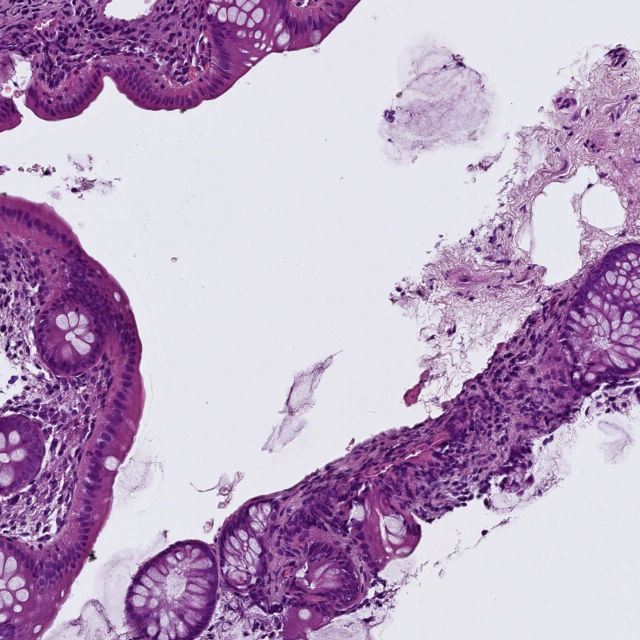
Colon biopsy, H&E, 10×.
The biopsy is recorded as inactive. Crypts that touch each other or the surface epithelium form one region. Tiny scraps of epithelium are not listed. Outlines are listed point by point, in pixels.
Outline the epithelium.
0,93 0,133 15,128 21,122 23,116 14,99
362,0 324,0 311,7 289,0 198,0 212,51 208,68 191,83 171,86 142,65 113,57 72,79 32,80 22,92 23,104 44,120 66,120 96,100 107,77 143,109 193,109 226,93 268,55 320,44
0,193 0,230 41,248 53,267 53,294 33,331 37,354 63,375 87,370 102,357 111,360 114,371 109,400 85,446 68,527 41,549 0,535 0,639 39,639 109,517 114,482 146,399 143,346 127,295 69,225 44,204
637,241 613,248 585,273 553,336 547,361 571,396 583,398 639,370
21,415 0,418 0,496 24,487 38,472 46,452 37,423
273,495 257,496 226,521 214,547 186,539 148,560 124,600 125,623 138,639 196,639 213,617 221,583 238,597 253,592 272,566 272,545 285,512
397,473 378,477 356,499 359,513 347,520 358,553 377,581 392,561 408,558 422,537 409,511 409,487
328,537 314,536 294,544 282,557 276,577 289,596 283,639 311,639 312,633 341,615 362,595 362,583 354,562 340,544
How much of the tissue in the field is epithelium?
About 35%.